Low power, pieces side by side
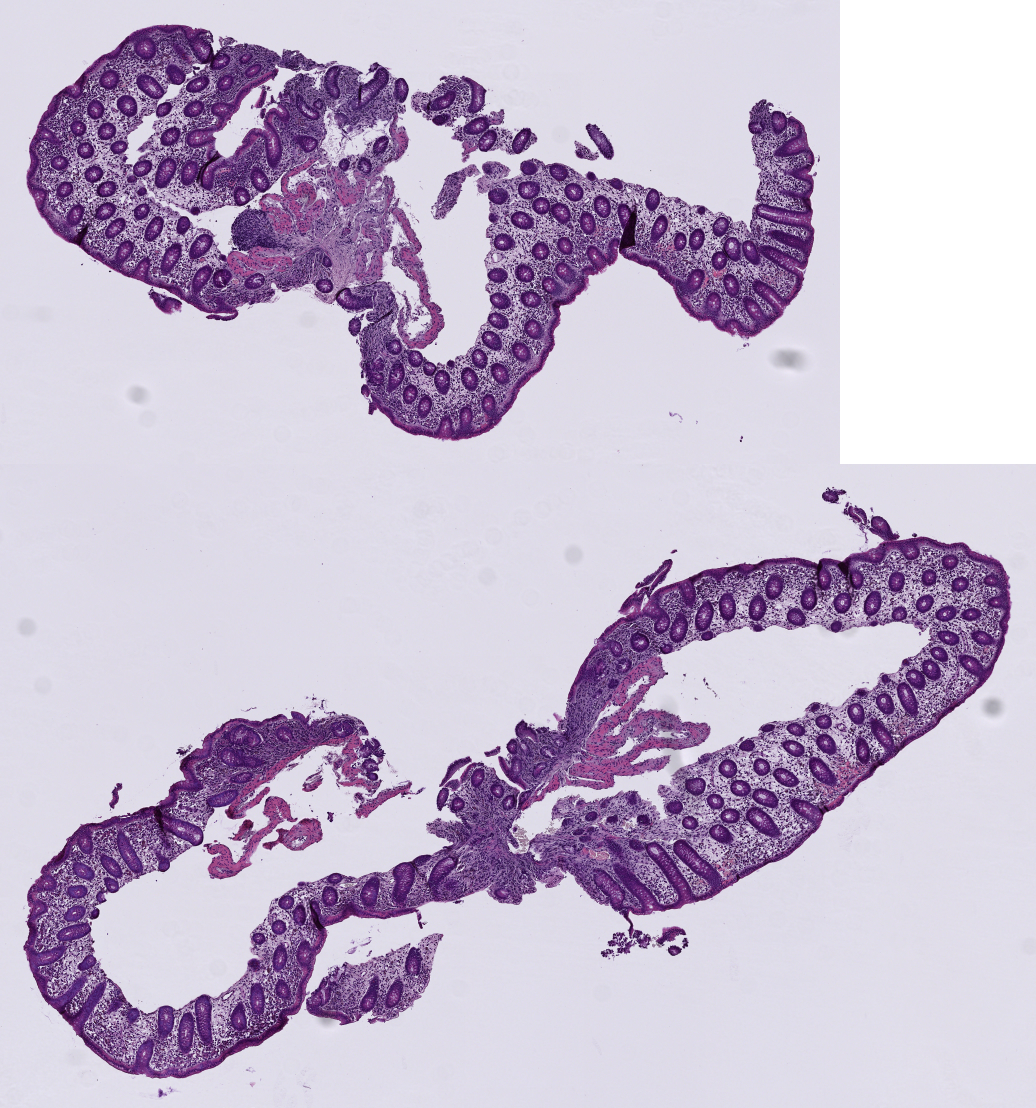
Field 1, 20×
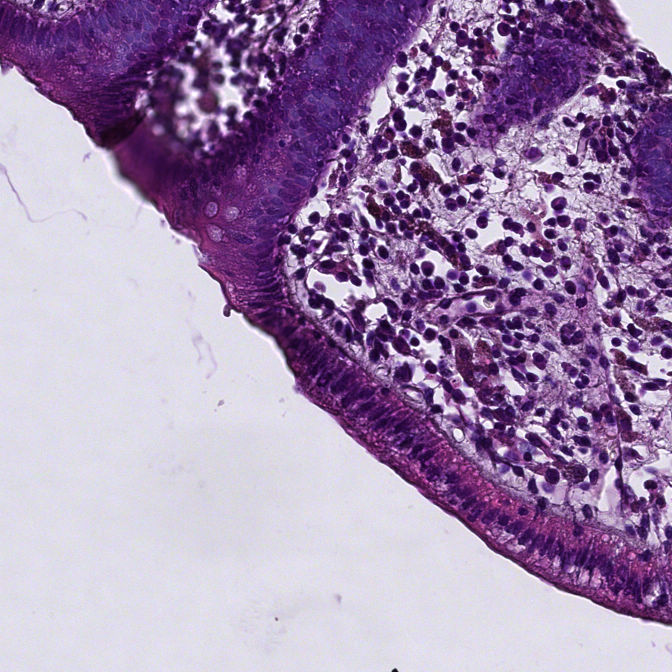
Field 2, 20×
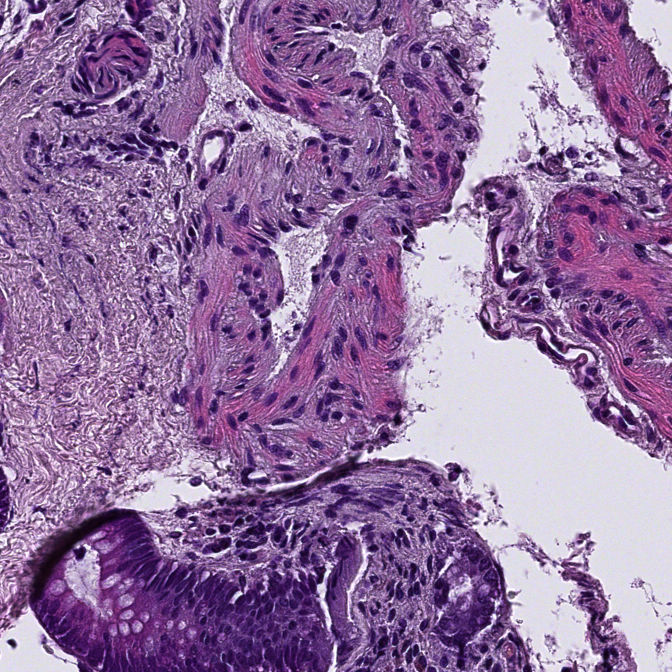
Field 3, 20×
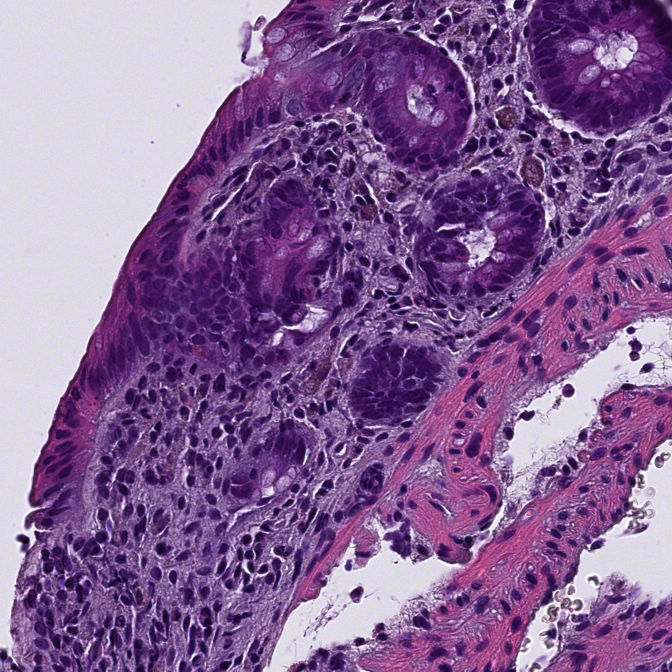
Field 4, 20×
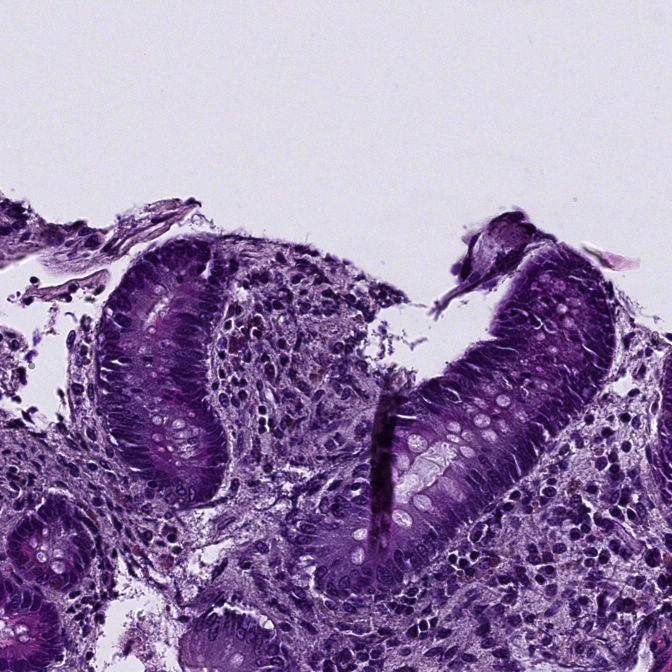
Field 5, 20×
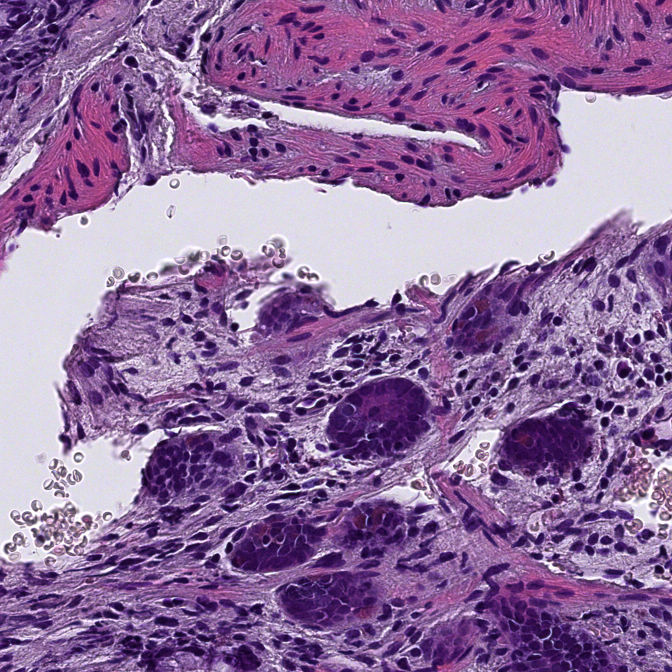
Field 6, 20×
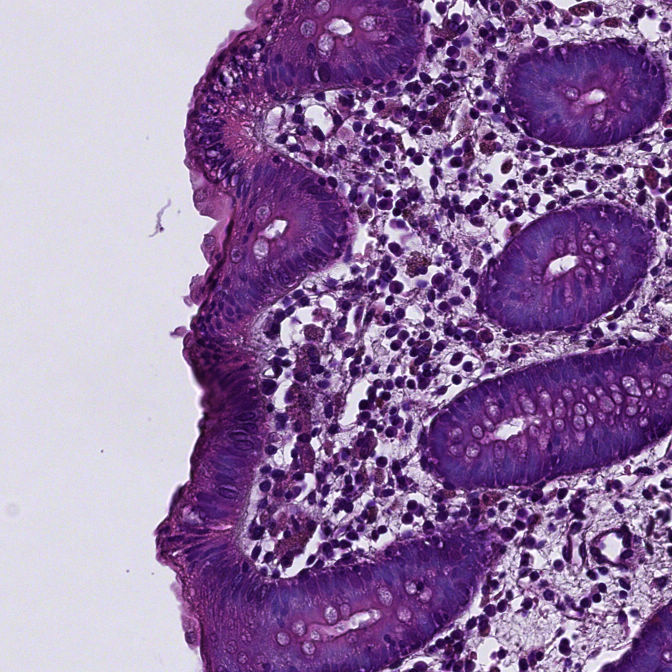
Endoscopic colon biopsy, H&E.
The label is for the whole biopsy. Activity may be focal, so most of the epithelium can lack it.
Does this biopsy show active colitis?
Inactive: the epithelium is free of neutrophils.